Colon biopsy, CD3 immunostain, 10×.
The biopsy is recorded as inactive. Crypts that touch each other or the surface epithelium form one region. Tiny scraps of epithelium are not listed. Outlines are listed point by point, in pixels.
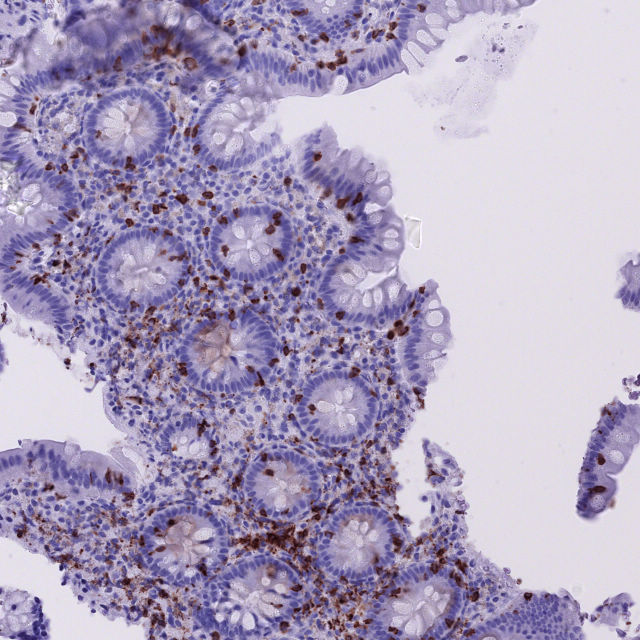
Epithelium makes up about 50% of the tissue, in 17 regions, 8 cut by the border.
Epithelium:
0,294 24,318 51,330 50,348 77,349 78,323 69,301 26,265 34,251 58,239 79,214 76,185 45,165 32,146 41,96 169,58 199,82 215,84 192,130 196,157 214,171 237,171 282,146 279,128 260,138 254,135 267,119 268,103 321,97 336,87 338,78 346,81 345,94 405,71 411,50 428,54 441,49 445,40 438,33 467,17 512,15 536,0 404,0 387,39 372,47 351,41 365,0 283,0 308,33 330,49 334,59 301,63 275,50 225,45 218,27 230,0 69,0 61,37 53,43 38,32 20,37 11,54 19,63 0,77
147,90 115,92 100,99 89,112 86,143 102,163 132,169 163,153 173,123 165,105
318,127 297,143 300,174 350,226 347,244 319,286 321,305 330,318 348,324 403,327 400,363 423,399 453,337 450,314 433,283 407,285 400,268 406,222 391,201 391,178 361,152 342,148 328,126
181,238 164,228 147,226 111,240 97,267 102,293 129,313 154,312 164,306 189,278 190,253
267,205 238,207 214,225 209,257 226,278 240,283 264,282 291,259 294,231 290,221
639,254 635,261 632,261 621,269 619,274 621,286 617,292 617,298 620,303 627,309 639,312
271,324 249,307 211,313 185,335 178,350 181,373 191,385 212,394 243,393 261,385 279,365
326,370 311,378 296,399 296,411 300,423 315,441 323,445 347,445 358,441 372,428 378,411 378,395 353,371
0,453 0,489 17,477 28,476 73,497 129,497 137,484 137,466 121,454 108,457 84,450 71,442 38,440
136,544 136,564 173,590 197,590 189,606 205,633 218,639 265,639 286,627 301,608 304,584 279,558 259,554 228,564 233,540 212,509 178,505 158,513
165,426 159,437 159,450 175,463 201,465 213,460 219,453 219,442 206,419 186,413
263,452 244,479 249,502 274,520 299,518 319,499 320,470 295,451
376,505 344,507 329,519 317,540 314,561 339,583 355,585 382,576 405,545 394,517
639,405 615,402 602,412 579,475 577,508 586,519 596,518 613,505 619,487 617,476 639,443
1,586 3,615 0,619 0,637 45,639 48,635 48,620 40,602 23,591
461,577 437,561 398,567 363,604 371,639 441,639 463,607
584,616 566,596 528,592 461,639 586,639